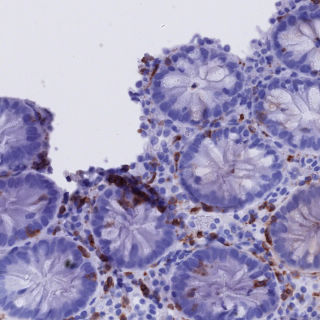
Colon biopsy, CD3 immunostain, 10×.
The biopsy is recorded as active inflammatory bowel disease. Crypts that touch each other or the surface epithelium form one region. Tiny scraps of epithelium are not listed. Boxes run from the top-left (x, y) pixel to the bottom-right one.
Epithelium:
(0, 97) to (44, 167)
(151, 45) to (246, 125)
(177, 119) to (284, 212)
(253, 78) to (319, 151)
(272, 6) to (319, 77)
(0, 238) to (97, 319)
(0, 174) to (61, 247)
(92, 181) to (175, 269)
(171, 246) to (278, 319)
(268, 185) to (319, 271)
Epithelium makes up about 60% of the tissue, in 10 regions, 7 cut by the border.